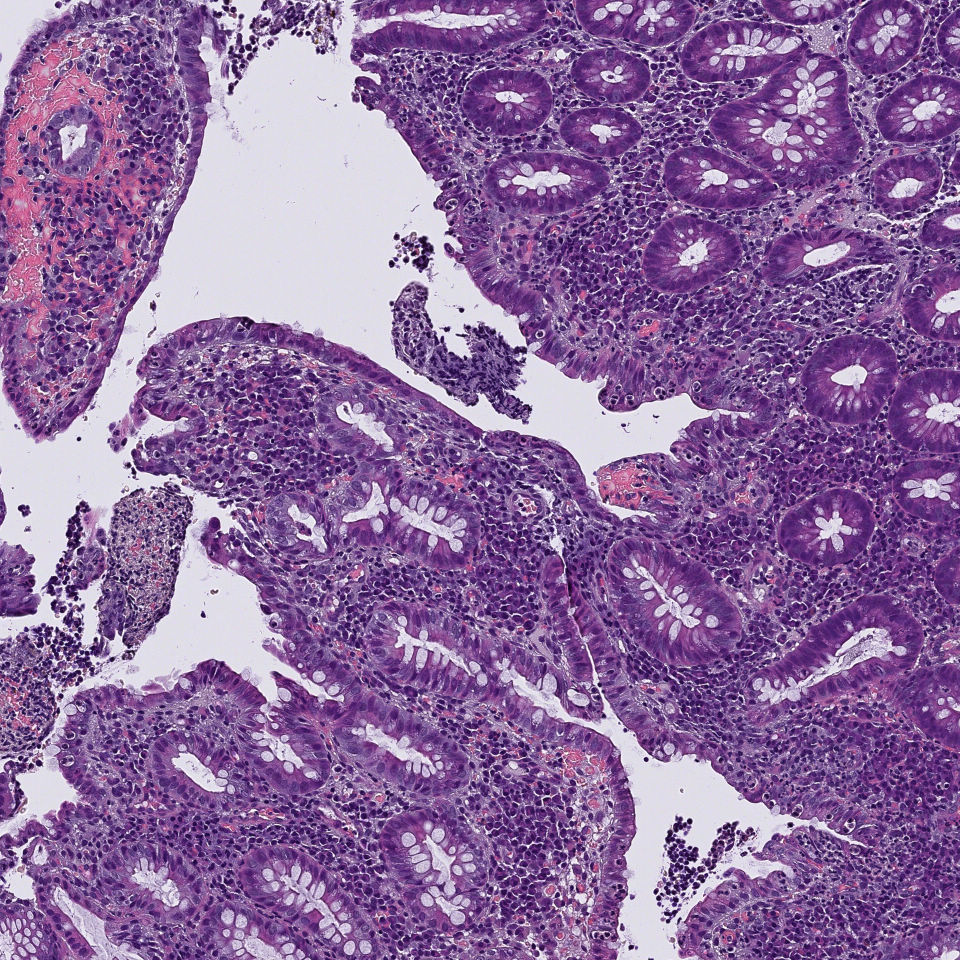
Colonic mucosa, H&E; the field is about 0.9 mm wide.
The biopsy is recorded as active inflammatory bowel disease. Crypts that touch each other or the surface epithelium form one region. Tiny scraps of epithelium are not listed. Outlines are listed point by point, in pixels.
Epithelium makes up about 40% of the tissue, in 38 regions, 21 cut by the border.
Epithelium:
(205, 7) (196, 6) (185, 10) (178, 27) (177, 51) (179, 73) (184, 83) (185, 98) (191, 115) (191, 141) (188, 145) (183, 190) (164, 225) (144, 275) (139, 280) (132, 297) (113, 325) (110, 336) (104, 346) (102, 357) (93, 369) (91, 381) (87, 389) (77, 401) (63, 411) (46, 411) (36, 400) (26, 375) (24, 365) (24, 324) (29, 318) (28, 309) (21, 302) (3, 303) (0, 299) (8, 284) (10, 268) (16, 262) (14, 255) (15, 238) (5, 229) (7, 218) (3, 215) (0, 208) (6, 131) (14, 112) (14, 95) (26, 72) (48, 43) (56, 40) (64, 31) (74, 27) (82, 28) (88, 24) (104, 21) (129, 12) (145, 11) (153, 8) (158, 0) (89, 0) (81, 2) (67, 10) (60, 17) (44, 22) (29, 37) (9, 74) (9, 82) (4, 91) (3, 109) (0, 115) (0, 371) (3, 375) (2, 389) (7, 401) (16, 412) (27, 433) (37, 439) (49, 439) (57, 433) (64, 432) (70, 427) (76, 417) (92, 403) (103, 382) (106, 369) (116, 352) (128, 314) (133, 310) (159, 271) (160, 259) (164, 254) (167, 241) (173, 231) (175, 219) (187, 199) (189, 189) (195, 177) (204, 142) (204, 131) (210, 117) (205, 109) (205, 105) (210, 103) (212, 99) (209, 92) (208, 71) (199, 55) (200, 51) (197, 46) (201, 42) (202, 36) (211, 38) (212, 47) (218, 53) (225, 49) (227, 43) (225, 31) (213, 14)
(72, 104) (50, 117) (41, 138) (46, 143) (46, 155) (56, 172) (73, 180) (81, 180) (99, 161) (104, 131) (90, 108)
(374, 4) (365, 11) (363, 19) (384, 23) (355, 39) (350, 56) (362, 70) (377, 74) (381, 83) (359, 76) (354, 90) (367, 110) (381, 111) (386, 120) (394, 124) (426, 178) (440, 190) (432, 206) (445, 216) (448, 226) (445, 234) (461, 247) (457, 251) (447, 242) (444, 251) (466, 268) (484, 297) (517, 320) (520, 332) (539, 358) (571, 379) (588, 383) (604, 380) (606, 385) (598, 400) (606, 409) (637, 410) (643, 400) (644, 366) (622, 352) (587, 353) (561, 338) (540, 297) (499, 267) (491, 250) (493, 231) (487, 211) (469, 189) (465, 177) (443, 152) (428, 125) (384, 87) (389, 74) (381, 57) (392, 50) (479, 54) (529, 37) (543, 26) (547, 18) (543, 1) (386, 0); excluding (409, 16) (412, 14) (416, 15) (420, 13) (433, 13) (436, 17) (438, 17) (442, 13) (445, 13) (449, 15) (459, 15) (472, 18) (488, 17) (489, 20) (483, 25) (463, 24) (459, 27) (450, 28) (436, 27) (423, 23) (417, 19) (411, 19)
(472, 81) (463, 108) (470, 121) (483, 132) (501, 136) (528, 132) (542, 124) (552, 109) (550, 89) (537, 73) (494, 69)
(561, 126) (562, 137) (569, 145) (589, 155) (606, 158) (628, 150) (641, 136) (640, 125) (631, 115) (608, 107) (591, 106) (577, 110)
(572, 69) (572, 78) (582, 92) (612, 104) (637, 99) (650, 84) (650, 73) (643, 62) (619, 49) (595, 49)
(576, 3) (580, 21) (594, 35) (629, 39) (651, 47) (681, 38) (694, 21) (694, 10) (686, 0) (578, 0)
(686, 46) (681, 64) (696, 80) (769, 80) (755, 95) (721, 108) (711, 123) (720, 141) (757, 168) (715, 148) (684, 147) (665, 166) (673, 195) (701, 208) (765, 204) (776, 185) (813, 193) (854, 169) (862, 139) (848, 109) (847, 73) (837, 59) (781, 24) (759, 21) (714, 24)
(762, 1) (767, 10) (782, 22) (797, 26) (815, 26) (838, 18) (864, 0)
(913, 4) (905, 0) (879, 0) (870, 3) (859, 14) (848, 40) (848, 51) (861, 71) (883, 75) (904, 65) (914, 56) (921, 42) (924, 22)
(959, 81) (936, 74) (920, 75) (881, 104) (876, 115) (882, 134) (908, 145) (952, 134) (959, 128)
(959, 9) (942, 25) (938, 35) (938, 48) (942, 56) (950, 64) (958, 68)
(485, 186) (492, 198) (517, 215) (551, 215) (589, 202) (604, 190) (608, 175) (596, 163) (571, 155) (523, 152) (494, 163); excluding (513, 181) (517, 176) (529, 179) (532, 178) (536, 173) (549, 173) (552, 175) (563, 174) (569, 177) (567, 182) (561, 182) (551, 186) (540, 182) (534, 188) (530, 188) (523, 184) (516, 184)
(736, 236) (705, 219) (676, 217) (656, 233) (646, 248) (645, 276) (668, 293) (682, 293) (711, 283) (737, 265) (741, 246)
(764, 275) (781, 289) (803, 287) (809, 283) (811, 272) (825, 279) (859, 265) (882, 263) (888, 259) (888, 246) (866, 232) (817, 221) (775, 243); excluding (845, 251) (844, 255) (826, 264) (820, 264) (815, 266) (808, 264) (804, 261) (804, 258) (807, 254) (831, 245) (836, 245) (839, 249)
(925, 156) (892, 158) (877, 170) (873, 177) (874, 196) (877, 205) (884, 212) (898, 219) (906, 219) (936, 196) (941, 185) (941, 173) (936, 164)
(959, 201) (945, 204) (924, 223) (918, 237) (925, 245) (936, 249) (959, 245) (959, 227) (954, 228) (945, 223) (947, 219) (959, 223)
(108, 426) (111, 436) (107, 439) (107, 443) (116, 452) (124, 449) (129, 437) (136, 438) (141, 426) (146, 424) (151, 416) (174, 425) (172, 431) (163, 436) (150, 438) (144, 444) (138, 443) (132, 450) (131, 456) (133, 462) (143, 472) (156, 475) (178, 474) (181, 470) (173, 455) (204, 435) (207, 430) (207, 421) (202, 413) (172, 392) (171, 382) (178, 364) (192, 352) (226, 343) (248, 343) (289, 349) (384, 387) (436, 418) (441, 427) (465, 433) (475, 440) (482, 441) (494, 451) (523, 452) (531, 447) (547, 450) (558, 462) (560, 471) (578, 504) (597, 519) (652, 535) (669, 532) (678, 519) (678, 512) (672, 506) (657, 499) (646, 499) (639, 505) (638, 510) (646, 511) (647, 515) (634, 514) (620, 519) (602, 504) (597, 493) (587, 483) (579, 463) (557, 441) (520, 434) (509, 429) (483, 430) (430, 395) (403, 381) (363, 353) (283, 324) (257, 322) (247, 317) (216, 318) (190, 323) (154, 345) (137, 369) (144, 385) (134, 394) (124, 415)
(771, 403) (749, 386) (719, 380) (713, 371) (703, 381) (696, 382) (690, 391) (697, 406) (710, 411) (711, 415) (682, 428) (670, 447) (670, 455) (649, 452) (613, 462) (645, 459) (666, 478) (677, 483) (689, 482) (709, 468) (712, 448) (728, 438) (753, 439) (769, 432) (774, 422)
(871, 336) (842, 336) (819, 348) (801, 380) (808, 411) (851, 425) (867, 421) (881, 409) (898, 365) (892, 349); excluding (866, 372) (866, 376) (862, 382) (856, 381) (849, 385) (839, 383) (832, 379) (836, 373) (854, 366) (859, 366)
(905, 380) (889, 412) (895, 438) (916, 451) (959, 453) (959, 413) (947, 422) (927, 416) (930, 408) (940, 404) (959, 408) (959, 373) (927, 370)
(959, 264) (927, 273) (905, 294) (904, 312) (918, 333) (959, 343) (959, 309) (944, 312) (937, 308) (945, 295) (959, 291)
(323, 395) (317, 405) (321, 428) (359, 467) (330, 506) (285, 492) (266, 507) (278, 549) (316, 561) (351, 544) (390, 547) (442, 570) (464, 566) (479, 542) (479, 519) (471, 503) (439, 482) (404, 473) (399, 456) (407, 433) (377, 396) (353, 384); excluding (337, 408) (348, 403) (351, 410) (355, 414) (364, 415) (369, 422) (374, 424) (374, 428) (377, 431) (383, 431) (392, 441) (392, 443) (389, 445) (385, 441) (382, 442) (378, 439) (375, 439) (362, 430) (356, 423) (343, 420) (338, 415)
(865, 499) (847, 489) (812, 498) (785, 518) (781, 544) (793, 558) (818, 567) (854, 558) (873, 532) (874, 519)
(897, 473) (894, 493) (906, 511) (934, 523) (944, 523) (959, 516) (959, 464) (919, 460) (907, 464)
(0, 541) (0, 618) (34, 614) (39, 598) (33, 592) (34, 579) (25, 565) (27, 555)
(467, 759) (455, 743) (428, 723) (366, 691) (348, 668) (317, 644) (286, 602) (271, 572) (217, 524) (209, 525) (200, 538) (209, 559) (255, 586) (263, 612) (283, 639) (281, 646) (273, 650) (274, 655) (322, 692) (313, 694) (297, 681) (275, 672) (278, 689) (287, 694) (272, 702) (242, 674) (211, 659) (181, 675) (171, 686) (153, 683) (142, 692) (99, 686) (76, 694) (66, 706) (65, 724) (54, 745) (62, 775) (84, 803) (64, 803) (41, 821) (32, 820) (0, 838) (0, 879) (20, 863) (26, 874) (35, 877) (34, 902) (24, 900) (0, 908) (0, 959) (65, 959) (69, 954) (76, 959) (101, 959) (63, 908) (64, 900) (98, 917) (113, 946) (142, 959) (160, 959) (160, 942) (147, 921) (180, 922) (191, 917) (202, 903) (201, 878) (180, 856) (160, 846) (142, 842) (122, 846) (98, 867) (100, 889) (126, 910) (129, 918) (93, 904) (73, 885) (69, 873) (58, 868) (59, 842) (71, 830) (74, 820) (93, 820) (94, 805) (104, 797) (88, 770) (83, 746) (92, 717) (106, 700) (120, 707) (147, 709) (189, 701) (203, 691) (227, 694) (238, 708) (237, 737) (243, 755) (276, 788) (289, 794) (316, 790) (330, 776) (329, 754) (309, 720) (330, 726) (347, 751) (371, 773) (424, 796) (446, 796) (462, 787) (468, 778)
(370, 626) (370, 651) (386, 673) (441, 694) (491, 704) (534, 737) (589, 758) (607, 778) (613, 801) (612, 834) (588, 919) (588, 959) (618, 957) (619, 918) (628, 889) (626, 854) (637, 830) (628, 774) (609, 738) (552, 715) (522, 695) (513, 681) (504, 678) (505, 673) (522, 677) (540, 692) (546, 681) (552, 680) (553, 695) (568, 714) (579, 719) (604, 720) (608, 704) (653, 758) (668, 762) (674, 756) (709, 761) (746, 801) (778, 810) (782, 816) (817, 820) (830, 829) (802, 825) (789, 835) (776, 833) (760, 852) (752, 854) (757, 862) (780, 862) (789, 867) (791, 877) (774, 870) (765, 878) (751, 878) (736, 869) (733, 879) (711, 891) (678, 930) (680, 954) (688, 959) (714, 959) (711, 930) (750, 898) (762, 900) (774, 893) (797, 891) (817, 874) (843, 866) (850, 859) (871, 857) (881, 845) (882, 831) (864, 813) (820, 791) (807, 792) (774, 782) (720, 743) (653, 721) (635, 700) (598, 617) (559, 559) (546, 565) (542, 583) (568, 663) (566, 674) (511, 643) (490, 639) (440, 612) (413, 604) (386, 605)
(613, 550) (607, 569) (613, 603) (649, 652) (695, 665) (730, 650) (740, 633) (739, 613) (701, 566) (649, 538) (630, 538)
(745, 685) (744, 708) (762, 724) (875, 688) (925, 733) (959, 750) (959, 668) (946, 664) (912, 672) (923, 633) (888, 597) (861, 598) (814, 626) (793, 651); excluding (883, 634) (884, 640) (890, 646) (883, 654) (868, 658) (834, 674) (827, 672) (827, 667) (832, 659) (852, 638) (863, 631) (880, 631)
(947, 556) (937, 567) (935, 573) (935, 584) (940, 593) (945, 598) (959, 605) (959, 547)
(154, 745) (152, 769) (168, 794) (196, 810) (224, 812) (247, 805) (254, 791) (243, 764) (215, 741) (196, 732) (172, 731); excluding (173, 760) (179, 758) (182, 754) (190, 754) (194, 756) (204, 769) (214, 777) (214, 781) (222, 788) (222, 790) (212, 791) (205, 789) (183, 770) (177, 767) (173, 763)
(7, 770) (0, 773) (0, 822) (13, 813) (13, 793)
(246, 861) (243, 884) (253, 900) (310, 932) (341, 959) (380, 958) (382, 948) (370, 923) (312, 859) (287, 847) (266, 847)
(398, 816) (382, 833) (381, 845) (405, 904) (439, 932) (466, 930) (485, 906) (488, 860) (480, 839) (444, 807)
(200, 925) (200, 941) (216, 959) (323, 959) (287, 924) (246, 906) (215, 906)
(534, 959) (519, 944) (509, 947) (498, 947) (493, 954) (480, 956) (475, 959)
(959, 930) (931, 928) (902, 938) (889, 946) (885, 959) (959, 959)